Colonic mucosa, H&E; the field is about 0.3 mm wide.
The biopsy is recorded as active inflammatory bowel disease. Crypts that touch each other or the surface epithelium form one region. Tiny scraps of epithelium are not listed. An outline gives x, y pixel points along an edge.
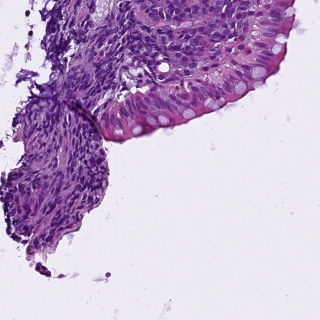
Epithelium makes up about 20% of the tissue, in 1 region, 1 cut by the border.
Epithelium:
296,0 256,0 257,30 249,54 183,87 153,88 109,102 91,116 95,137 119,144 218,111 264,84 287,54 287,40 297,23